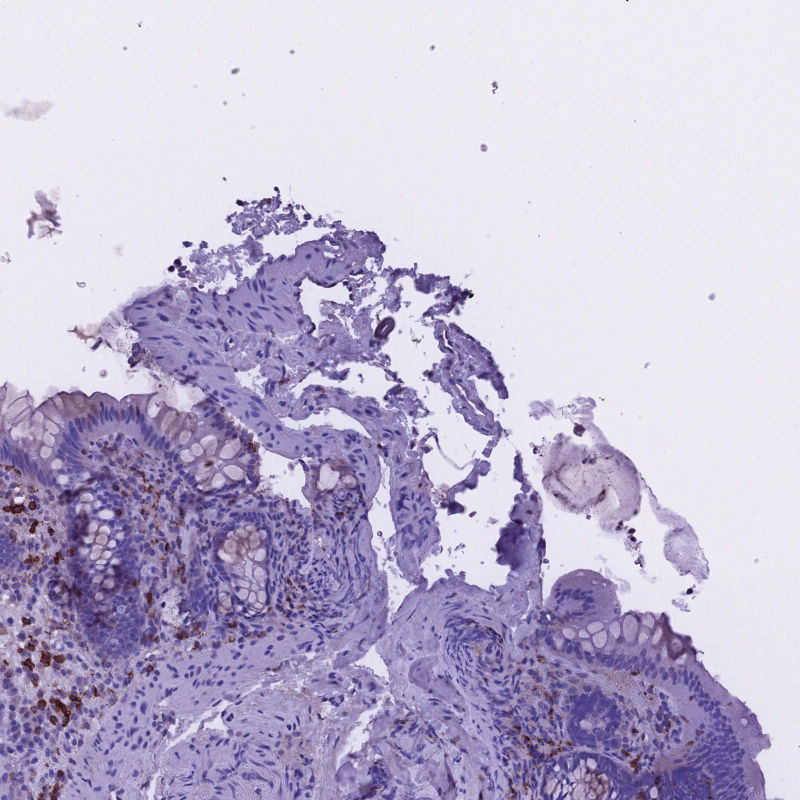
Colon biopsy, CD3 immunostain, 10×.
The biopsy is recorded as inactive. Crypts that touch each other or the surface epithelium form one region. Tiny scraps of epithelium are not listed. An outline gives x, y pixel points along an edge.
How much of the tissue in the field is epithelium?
About 20%.
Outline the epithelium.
(1, 391) (0, 471) (57, 495) (79, 621) (100, 658) (125, 660) (144, 638) (139, 538) (118, 483) (90, 463) (90, 445) (130, 435) (194, 490) (217, 497) (257, 484) (259, 447) (212, 395) (186, 411) (155, 393) (62, 392) (36, 406)
(258, 510) (236, 511) (213, 538) (215, 620) (222, 625) (259, 621) (270, 611) (274, 532)
(0, 515) (0, 573) (13, 575) (22, 569) (24, 549) (15, 530)
(191, 533) (186, 543) (185, 595) (190, 616) (201, 621) (209, 616) (208, 582) (200, 554) (199, 536)
(554, 584) (533, 617) (531, 640) (617, 685) (648, 683) (667, 692) (681, 712) (684, 734) (672, 757) (650, 771) (636, 772) (587, 751) (547, 760) (541, 799) (780, 799) (766, 795) (757, 760) (764, 745) (759, 722) (711, 675) (690, 636) (657, 614) (624, 612) (614, 585) (599, 573) (577, 570)
(570, 689) (566, 696) (567, 734) (578, 744) (592, 749) (620, 747) (625, 740) (626, 723) (618, 704) (597, 688) (576, 686)